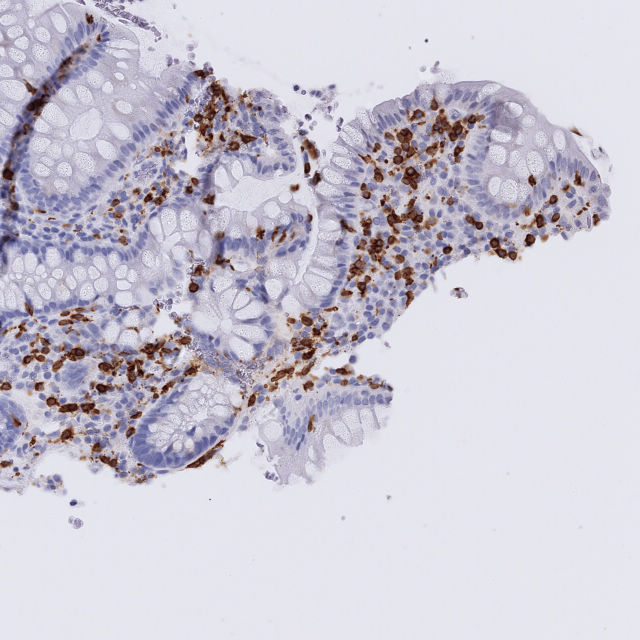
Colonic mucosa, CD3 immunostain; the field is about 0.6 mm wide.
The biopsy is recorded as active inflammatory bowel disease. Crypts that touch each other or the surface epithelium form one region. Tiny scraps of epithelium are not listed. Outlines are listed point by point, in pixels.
Epithelium:
611,188 569,130 491,79 426,81 340,128 316,170 281,126 291,118 288,107 253,87 247,96 263,114 272,153 221,149 201,169 196,192 161,204 133,239 102,245 1,237 0,339 17,321 82,311 100,315 80,329 84,349 136,357 154,338 157,302 187,280 190,310 176,321 194,342 194,358 130,445 137,462 177,471 231,436 248,406 245,371 288,350 279,318 292,311 284,300 290,296 307,316 335,305 350,274 368,166 406,125 452,109 467,115 476,132 464,156 464,188 497,221 530,217 568,184 600,224 610,216; excluding 215,177 219,176 219,170 223,169 228,180 236,187 238,181 232,172 235,162 241,167 244,177 250,177 263,183 272,181 276,177 282,179 296,173 302,167 314,198 314,208 311,209 294,198 286,202 281,202 277,198 270,198 251,212 235,211 227,205 216,204 225,190 216,182
0,0 0,168 37,209 80,212 171,129 208,76 172,56 158,73 146,68 132,30 71,1 35,11
88,363 76,361 67,365 61,374 61,379 69,389 78,390 87,384 92,372 92,368
6,398 0,398 0,458 13,449 26,424 24,410
393,394 368,389 330,390 312,397 301,396 295,403 285,394 264,402 256,412 254,425 269,459 274,462 280,484 289,485 296,477 308,485 314,483 314,475 307,472 306,466 311,464 317,472 325,467 325,437 346,447 361,445 367,423 375,430 382,427 377,410 389,408
Epithelium makes up about 60% of the tissue, in 5 regions, 3 cut by the border.